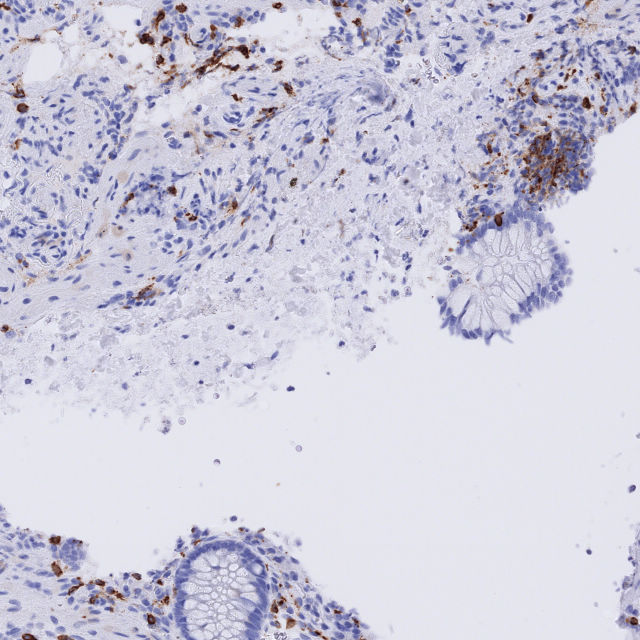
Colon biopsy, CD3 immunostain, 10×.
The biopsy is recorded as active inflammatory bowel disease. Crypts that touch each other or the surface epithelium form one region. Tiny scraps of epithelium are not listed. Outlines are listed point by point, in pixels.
Epithelium:
537,206 513,205 451,251 447,292 436,298 441,327 451,336 486,346 495,336 509,342 512,326 563,297 572,283 570,259
72,538 68,539 61,546 59,554 66,566 70,570 77,572 81,570 82,565 86,561 87,553 81,542
194,548 174,579 173,612 184,639 258,639 269,609 266,564 235,539
Epithelium makes up about 10% of the tissue, in 3 regions, 1 cut by the border.